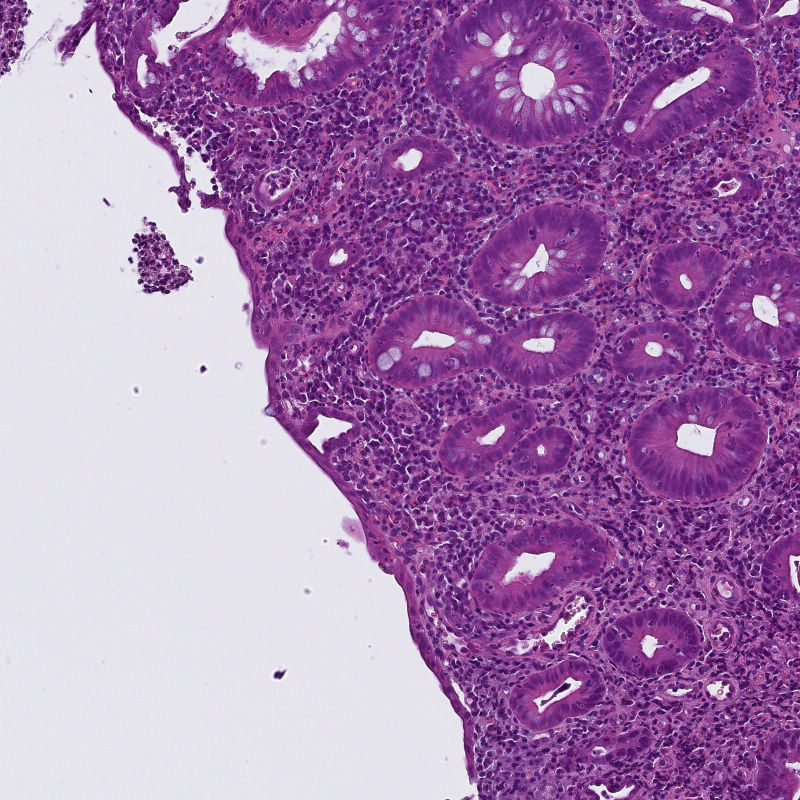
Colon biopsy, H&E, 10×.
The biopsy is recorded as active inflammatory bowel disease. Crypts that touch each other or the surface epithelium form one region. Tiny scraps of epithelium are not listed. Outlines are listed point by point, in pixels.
Epithelium:
84,0 85,5 80,21 67,28 67,33 59,44 59,50 62,53 61,57 64,60 71,57 81,40 92,27 95,28 95,47 99,63 114,87 114,100 134,127 152,142 164,149 170,156 175,169 180,175 180,184 178,186 171,186 168,190 178,196 179,206 186,211 191,205 189,193 195,184 193,181 187,180 184,158 179,155 178,148 172,143 170,134 167,131 162,135 156,134 152,125 141,119 139,110 121,89 120,80 107,67 106,46 108,35 106,29 109,26 109,22 105,15 104,0
124,74 131,91 147,100 184,64 203,55 225,97 251,107 330,90 373,61 390,41 400,11 395,0 301,0 291,9 270,0 232,0 210,31 166,65 157,59 153,36 190,0 161,0 132,31; excluding 340,18 339,32 325,48 324,55 309,60 293,73 275,71 262,80 231,47 231,37 234,34 248,32 253,38 268,45 296,49 306,44 330,15 336,13
433,43 429,91 505,143 531,147 577,136 595,124 611,95 606,45 588,26 567,20 556,0 482,1; excluding 529,63 549,70 554,77 553,86 550,91 539,99 527,95 523,89 522,69
752,0 695,0 727,12 729,19 682,0 637,0 650,22 671,30 703,31 709,43 658,67 634,88 611,129 617,147 635,157 648,156 736,110 750,97 756,69 731,36 756,18; excluding 709,71 708,78 699,85 668,102 663,107 655,106 655,101 664,90 674,83 681,83 685,78 700,69 707,69
772,0 771,10 772,12 776,14 787,2 789,1 797,2 796,11 794,13 779,15 777,19 781,23 792,29 799,26 799,0
200,192 198,196 200,205 203,208 214,208 222,210 225,213 225,235 235,250 238,262 250,282 253,303 250,321 252,337 259,349 268,352 268,357 265,362 265,375 267,379 269,403 264,411 266,415 274,418 293,437 297,445 332,480 340,492 353,506 353,509 362,521 366,533 366,543 368,544 369,555 386,574 392,575 400,585 407,602 410,637 418,647 425,664 439,681 442,691 449,700 453,710 462,721 463,746 467,762 467,777 470,783 477,783 478,772 476,769 474,752 476,724 469,711 461,702 452,684 451,676 442,666 435,650 430,645 423,620 419,614 419,604 414,588 414,581 393,548 388,544 383,533 379,530 373,512 367,506 352,483 346,479 332,460 332,453 335,450 348,447 360,436 362,425 354,416 346,412 341,412 332,406 316,406 311,408 307,412 306,417 300,422 294,422 289,417 286,409 282,405 282,397 280,394 282,383 284,381 284,347 280,338 274,333 268,318 263,313 261,285 248,255 246,240 239,231 236,205 232,199 225,194 208,194; excluding 309,439 309,437 319,425 319,416 336,419 342,422 349,423 351,425 347,430 341,432 338,435 324,439 320,448 314,445
293,166 279,165 263,172 254,185 254,194 260,202 272,205 289,196 296,187 300,175
358,244 340,240 322,246 314,256 313,265 325,277 336,277 358,261 362,255
452,153 432,139 403,139 382,154 369,170 367,182 372,189 396,190 448,164
606,222 586,209 538,207 486,245 473,266 474,283 486,298 507,307 566,297 600,268 610,241
713,249 683,242 661,251 652,262 649,279 656,298 675,310 700,306 724,271 724,260
763,185 745,171 730,170 694,186 691,194 699,200 715,199 723,204 745,204 760,198
788,253 741,262 714,308 719,337 749,361 778,362 799,351 799,260; excluding 755,297 765,297 777,310 777,320 778,321 776,325 773,325 760,319 755,314 753,306 753,301
369,362 377,376 403,388 481,368 527,387 543,386 577,372 591,356 597,333 590,320 571,312 543,315 499,333 460,302 420,297 378,331
691,337 670,322 643,324 623,337 614,353 614,366 620,375 633,381 675,374 693,358 695,344
574,440 569,432 555,426 526,436 535,422 535,412 526,402 510,400 459,421 445,438 439,457 448,469 464,476 482,474 507,461 517,472 536,477 561,470
730,388 689,390 660,401 637,422 629,460 652,491 702,503 730,494 751,475 767,431 753,404; excluding 679,429 683,425 696,425 713,429 715,435 712,452 709,455 701,454 680,447 678,445
611,546 593,528 573,520 527,528 487,550 471,591 487,610 532,611 572,584 597,574 608,562; excluding 554,555 549,565 538,573 533,575 528,571 520,572 509,580 506,579 506,575 513,569 518,558 523,554 536,556 545,553 552,553
683,613 648,609 620,618 607,630 603,650 633,676 647,679 672,673 701,649 697,628
778,542 768,553 761,578 764,590 773,597 799,602 799,534
600,674 585,661 569,659 519,685 510,705 525,726 549,730 584,715 601,701 605,687
652,738 649,732 643,729 626,734 597,736 584,741 578,748 577,754 598,766 617,765 636,759 650,746
799,730 777,732 760,751 756,778 759,799 799,799
640,784 629,778 613,776 607,779 598,779 592,781 586,785 584,790 585,793 590,798 600,799 600,797 595,791 590,788 592,785 599,786 603,784 607,790 611,793 617,792 623,787 626,788 632,786 633,788 626,796 615,797 613,799 631,799 633,795 639,790
Epithelium makes up about 35% of the tissue, in 24 regions, 9 cut by the border.